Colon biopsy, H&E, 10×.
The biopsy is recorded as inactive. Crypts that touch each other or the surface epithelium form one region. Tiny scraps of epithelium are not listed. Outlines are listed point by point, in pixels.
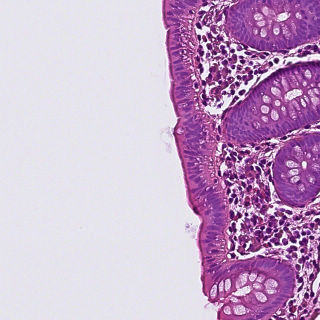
Epithelium:
162,0 170,98 176,115 173,134 188,202 200,220 197,244 202,289 219,307 218,319 271,319 292,297 296,276 291,265 279,258 260,255 237,260 228,256 230,211 217,180 216,129 197,93 192,20 199,9 215,0
319,60 288,65 256,85 228,111 224,138 249,145 318,122
225,21 225,29 238,42 278,53 319,37 319,0 243,0
319,132 289,141 275,158 273,184 286,205 300,208 319,194
Epithelium makes up about 60% of the tissue, in 4 regions, 4 cut by the border.